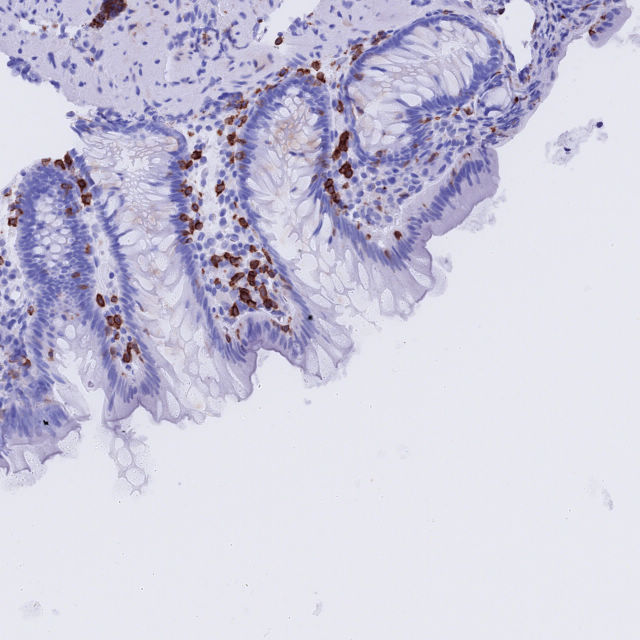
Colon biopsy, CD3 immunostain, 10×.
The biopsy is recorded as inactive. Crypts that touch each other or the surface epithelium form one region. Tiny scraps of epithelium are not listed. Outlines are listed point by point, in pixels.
Epithelium:
499,37 466,15 439,12 399,29 351,66 342,85 345,133 365,163 410,165 431,143 433,116 474,98 478,118 493,124 480,146 412,202 387,233 353,222 334,200 325,86 300,75 258,99 236,139 238,195 293,306 284,323 250,316 228,331 216,320 190,235 182,132 128,117 73,120 70,128 84,146 68,154 108,241 137,366 131,373 120,366 96,301 93,247 74,185 42,160 16,193 15,249 31,301 26,344 33,372 0,414 0,475 13,475 9,486 32,485 47,461 71,457 82,423 91,419 76,385 58,370 67,367 65,353 81,359 77,373 85,388 104,393 101,432 111,438 110,451 131,456 145,440 128,429 138,408 156,425 218,417 227,396 240,402 252,393 262,353 279,354 321,385 339,377 358,351 352,326 336,320 342,308 350,316 362,313 350,293 362,289 366,300 376,299 382,316 413,315 437,283 428,242 495,194 497,148 527,119 528,90 514,82; excluding 304,254 310,254 316,260 316,266 311,272 311,277 318,285 317,287 309,285 297,275 297,272 301,270 297,264; excluding 276,214 284,218 283,225 287,229 288,237 295,243 299,244 297,248 297,255 293,258 284,258 272,243 273,241 277,240 276,236 272,232 267,232 265,230 266,227 271,228 272,225 276,223 276,221 272,219
626,4 612,6 600,15 587,32 587,42 591,47 603,46 621,29 631,15 631,9
Epithelium makes up about 55% of the tissue, in 2 regions, 1 cut by the border.